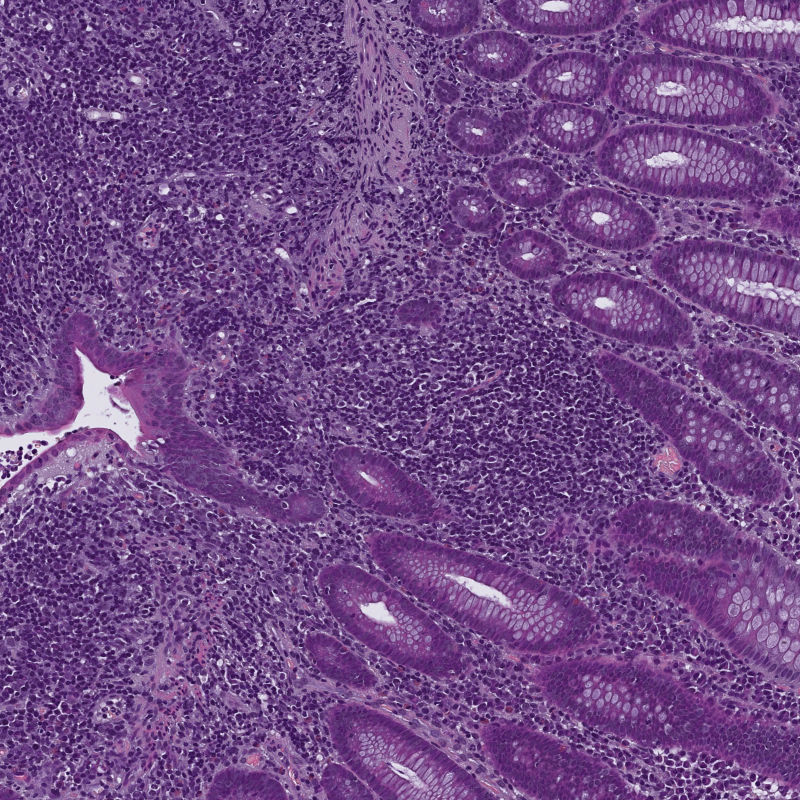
Colon biopsy, H&E, 10×.
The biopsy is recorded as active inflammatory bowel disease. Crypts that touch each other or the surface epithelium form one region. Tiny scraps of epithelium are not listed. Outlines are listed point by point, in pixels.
Epithelium:
410,14 416,25 429,34 443,38 470,31 478,23 483,11 479,0 412,0
434,83 432,92 440,102 447,104 456,100 460,96 460,92 446,81 439,79
447,134 462,150 489,157 512,145 524,134 527,124 523,116 514,112 496,115 479,108 465,108 450,119
465,44 463,61 466,66 494,82 502,83 517,78 525,72 532,60 532,50 524,40 498,30 473,36
500,4 504,19 530,34 559,37 610,27 626,7 624,0 502,0
529,74 528,85 545,101 533,127 564,153 585,152 604,138 607,120 590,107 602,98 661,122 626,127 600,149 597,166 615,182 662,197 749,207 783,189 785,174 765,155 685,127 747,126 772,113 768,92 739,68 653,52 633,55 612,70 596,55 569,51 547,57
639,23 668,46 799,65 799,0 677,0
450,195 449,208 452,215 466,229 483,233 501,222 502,210 487,190 478,186 460,186
489,174 489,182 497,194 524,208 535,209 552,203 561,195 562,181 549,167 524,157 498,164
500,247 499,259 504,268 516,277 528,281 543,280 557,274 566,258 565,251 557,242 534,230 516,233
563,200 560,220 570,234 589,245 626,252 647,245 656,233 656,223 642,207 611,191 579,189
653,259 657,277 704,309 799,339 799,261 700,239 668,246
747,216 748,219 764,229 789,238 799,239 799,210 785,207 761,208 750,212
0,423 0,436 52,434 68,427 85,400 85,358 122,385 122,393 135,411 140,429 134,449 105,427 78,432 59,442 0,490 0,514 8,500 34,473 60,456 91,444 107,445 136,469 171,475 186,487 233,509 275,522 312,524 325,512 324,503 313,488 277,497 248,485 234,471 229,451 186,414 188,364 179,353 172,350 120,351 108,345 93,321 82,313 72,316 54,339 53,382 46,397 29,413
399,310 401,321 414,326 427,325 437,319 440,314 439,308 427,299 408,302
554,286 555,307 597,333 650,348 692,348 694,363 709,382 762,422 799,441 797,370 750,350 697,345 687,317 664,296 610,272 575,273
600,358 597,368 615,395 656,424 704,479 760,504 781,496 784,476 737,424 649,370 612,353
334,457 335,477 343,491 360,506 382,515 432,522 441,517 437,500 386,457 357,447 339,450
614,518 613,542 635,551 632,574 684,605 736,655 799,689 797,566 714,514 679,502 641,501
307,639 308,655 325,676 362,692 373,687 376,680 372,672 339,641 324,634
321,575 319,587 325,603 355,638 399,665 437,679 455,676 461,669 462,658 451,639 400,592 351,565 338,565
371,543 378,565 405,589 516,653 572,650 592,630 593,614 578,599 487,556 396,532
331,710 328,728 347,767 334,764 322,774 328,799 498,799 394,718 357,702
482,734 494,768 532,798 648,799 614,770 540,732 494,723
536,673 544,696 585,724 649,747 720,756 799,795 799,728 732,714 646,661 544,662
206,799 289,799 282,786 270,776 244,768 221,772
Epithelium makes up about 30% of the tissue, in 26 regions, 12 cut by the border.